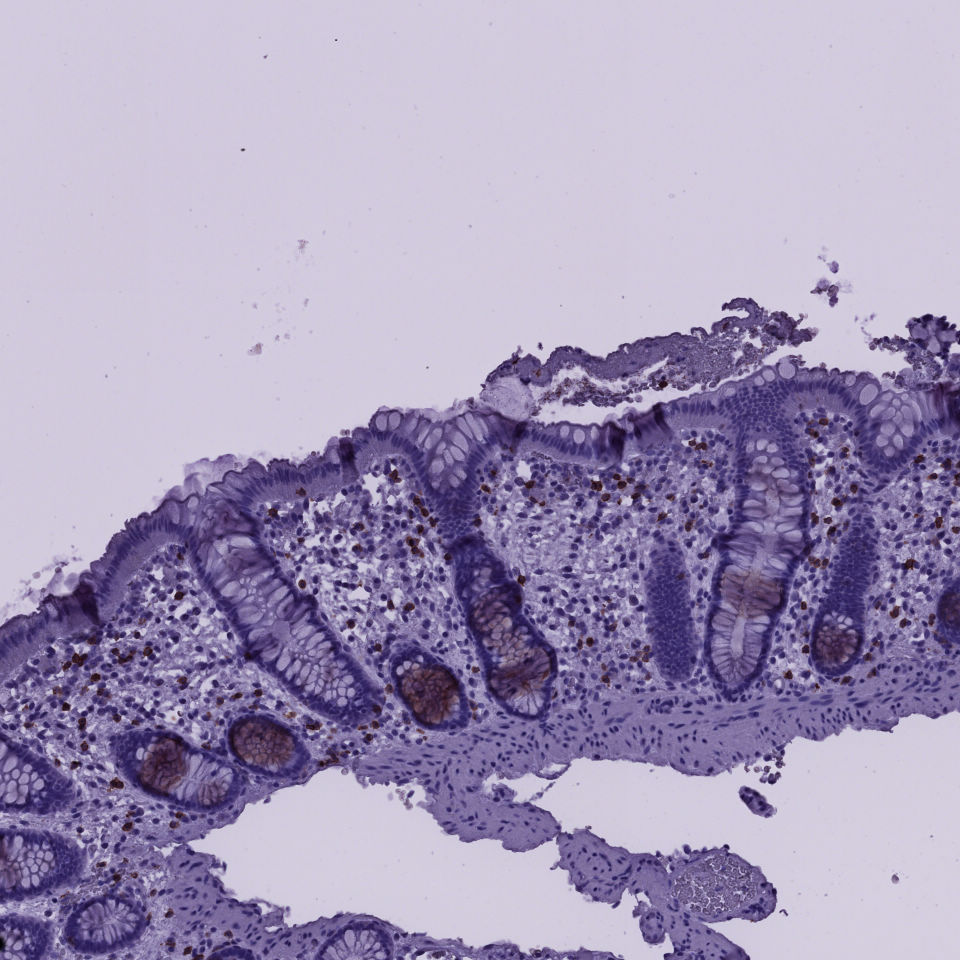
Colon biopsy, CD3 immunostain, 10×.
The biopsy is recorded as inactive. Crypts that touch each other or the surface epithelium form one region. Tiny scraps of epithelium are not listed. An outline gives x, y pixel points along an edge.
Epithelium:
959,330 945,316 912,317 905,327 934,365 926,373 901,370 893,382 788,356 714,390 602,422 519,417 486,402 450,416 386,407 302,461 215,461 204,483 189,475 155,509 127,523 67,592 46,595 34,611 0,626 0,688 43,648 108,621 143,566 159,550 177,545 247,662 343,728 370,723 383,708 379,686 272,552 257,506 332,494 384,458 399,456 435,514 487,688 507,714 540,720 551,708 557,656 522,613 518,586 490,549 478,503 481,469 498,454 533,452 607,467 694,428 729,440 734,469 732,514 716,545 703,643 695,632 686,556 672,541 650,553 647,632 662,676 686,679 701,650 715,688 727,702 736,701 763,676 811,549 815,505 799,416 823,409 845,417 869,475 894,477 928,442 959,434 959,353 951,352
867,511 853,517 840,541 828,595 812,627 811,659 822,674 850,672 866,643 866,599 880,562 879,531
959,574 942,592 936,605 935,636 943,644 959,643
0,731 0,813 44,818 72,808 78,799 76,783
309,760 301,739 268,714 239,715 229,724 227,742 238,767 172,730 122,731 105,738 110,760 134,787 176,808 204,813 236,801 242,770 291,781 300,777
398,652 389,671 398,699 416,723 429,731 454,731 466,726 471,712 460,680 419,647 410,646
0,829 0,903 49,895 81,879 87,858 74,840 48,831
142,908 123,893 105,892 75,909 64,929 64,938 74,950 83,954 104,955 124,950 137,943 145,933 147,922
0,915 0,959 44,959 53,944 54,933 45,922 24,915
208,959 256,959 251,951 242,947 229,947 215,952
394,944 379,921 357,922 340,927 313,959 394,959
Epithelium makes up about 35% of the tissue, in 11 regions, 7 cut by the border.